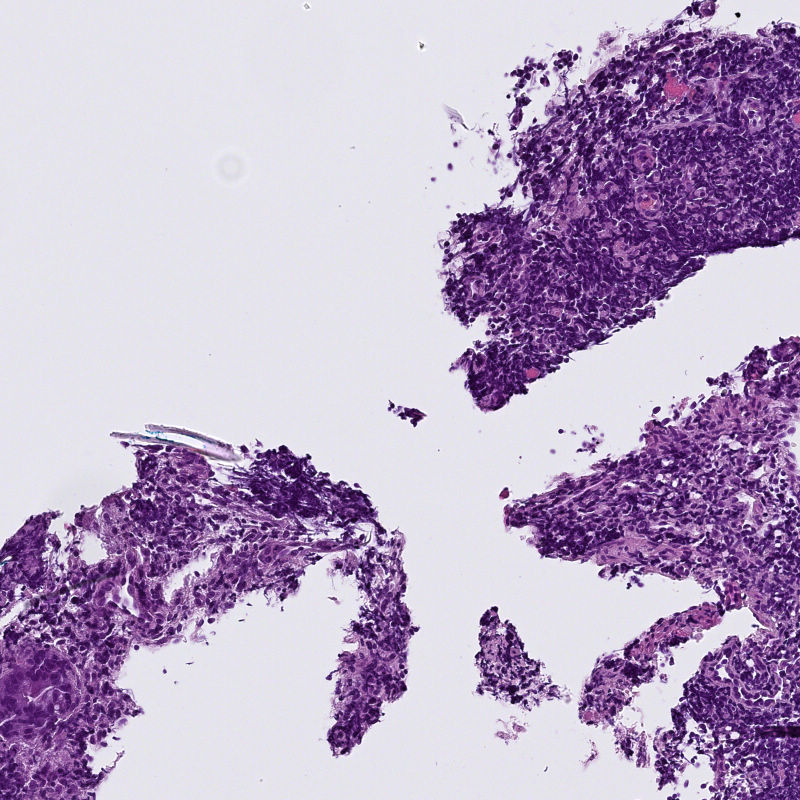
Colon biopsy, H&E, 10×.
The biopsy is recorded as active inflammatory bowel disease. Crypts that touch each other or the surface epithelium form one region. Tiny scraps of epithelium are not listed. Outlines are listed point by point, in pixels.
Epithelium:
(67, 657) (39, 650) (0, 681) (2, 738) (15, 744) (33, 743) (75, 711) (81, 678)
Epithelium makes up under 5% of the tissue, in 1 region, 1 cut by the border.